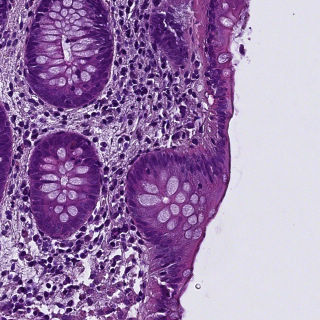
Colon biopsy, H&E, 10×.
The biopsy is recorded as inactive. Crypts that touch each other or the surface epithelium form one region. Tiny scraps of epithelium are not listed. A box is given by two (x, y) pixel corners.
Epithelium:
(0, 101)-(14, 206)
(24, 0)-(115, 110)
(126, 0)-(251, 319)
(29, 131)-(103, 238)
Epithelium makes up about 50% of the tissue, in 4 regions, 3 cut by the border.